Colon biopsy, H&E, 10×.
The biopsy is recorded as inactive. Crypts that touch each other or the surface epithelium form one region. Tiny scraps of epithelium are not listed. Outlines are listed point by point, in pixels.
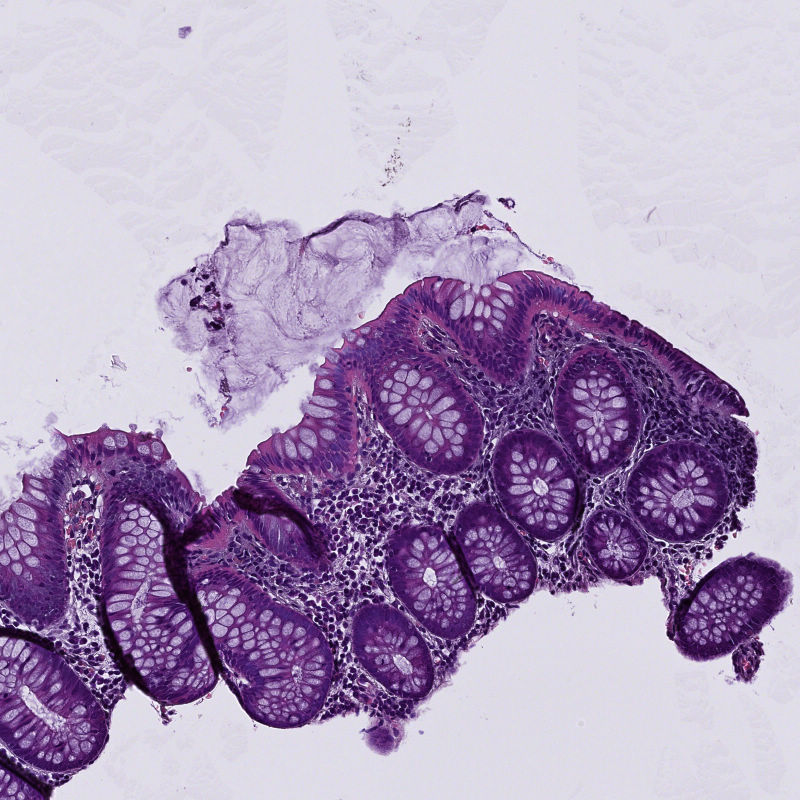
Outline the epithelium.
739,393 636,320 592,304 588,291 531,270 479,286 427,276 325,350 301,421 274,431 251,453 236,484 212,502 173,464 159,431 102,427 63,435 58,452 23,477 20,496 0,514 0,597 31,625 48,627 62,619 70,603 63,504 80,479 98,476 99,617 125,676 154,700 179,706 210,693 227,663 247,681 241,704 252,719 296,729 319,714 336,676 326,638 305,615 235,571 208,566 192,572 186,551 211,547 233,528 247,527 276,556 325,569 326,544 276,486 275,476 331,479 351,469 359,441 355,382 412,461 440,475 466,469 481,448 484,424 461,383 423,347 425,321 440,325 493,379 508,384 528,368 533,320 541,313 559,314 647,352 687,398 727,416 746,415
590,347 579,352 562,371 555,392 555,417 562,438 578,462 600,476 618,468 630,455 642,416 633,385 619,361 605,348
487,504 469,506 452,532 433,525 406,526 389,541 385,566 393,591 437,636 456,638 472,627 479,591 514,605 526,600 538,584 539,569 525,541
510,434 493,458 501,502 529,534 556,541 580,519 585,497 582,484 561,448 548,436 536,431
601,509 587,523 585,546 592,562 603,575 613,581 622,581 640,571 648,555 648,546 627,517 610,509
672,442 641,461 628,481 626,499 649,532 687,543 712,530 727,508 729,494 722,468 704,448
0,625 0,738 44,771 91,764 109,737 100,704 50,642
361,610 352,625 352,648 361,666 391,694 424,701 436,671 422,636 402,613 385,604
785,574 766,560 746,556 711,571 676,611 674,627 681,651 704,662 728,654 757,634 788,597 792,585
0,755 0,799 50,799 48,790 38,779 21,771
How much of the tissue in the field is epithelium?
About 55%.